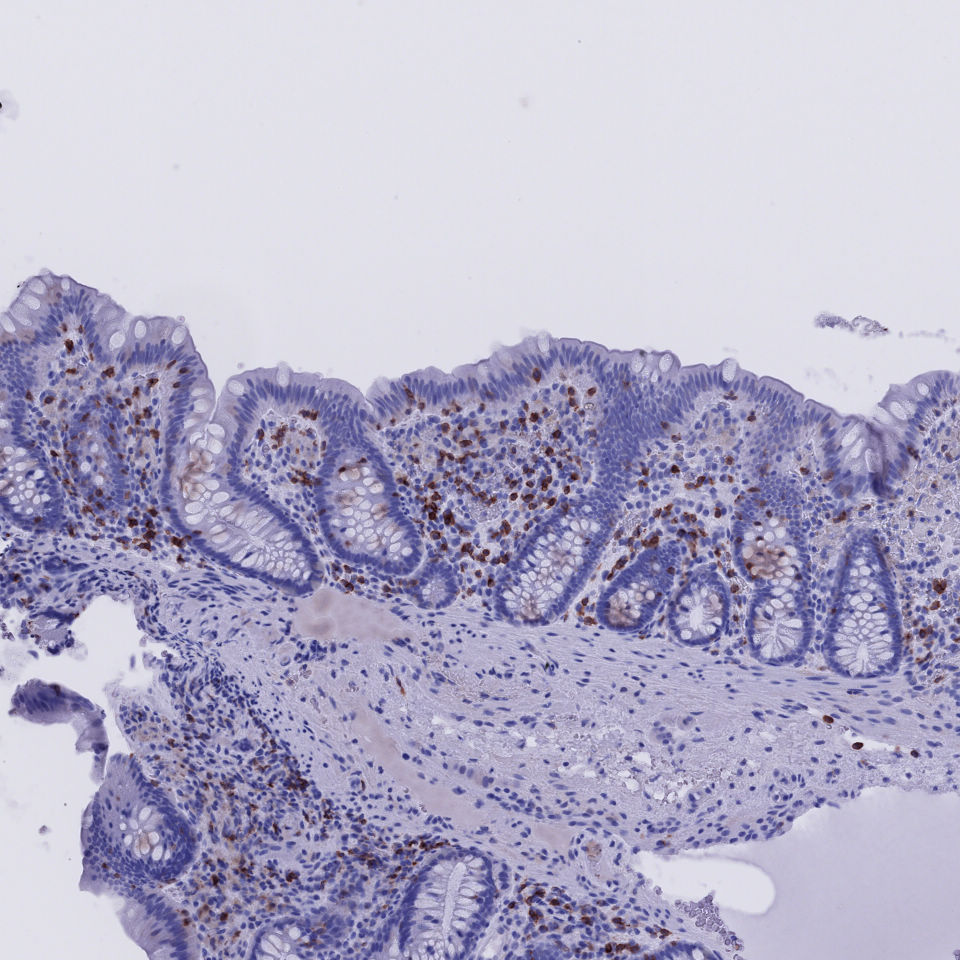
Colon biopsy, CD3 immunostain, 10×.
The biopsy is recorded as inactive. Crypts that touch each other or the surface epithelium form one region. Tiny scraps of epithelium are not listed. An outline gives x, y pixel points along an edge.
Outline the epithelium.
0,507 19,527 40,533 55,530 65,517 63,495 27,418 54,353 74,333 104,368 161,373 161,507 201,554 293,595 320,585 322,568 301,527 244,474 252,431 274,411 298,414 321,434 322,461 312,487 332,551 352,564 405,575 420,559 422,540 402,511 378,432 414,410 511,405 553,379 571,378 600,414 591,441 594,482 548,515 492,587 494,606 510,625 538,627 562,615 596,569 650,446 674,437 706,403 721,397 746,407 752,423 745,453 749,484 731,526 734,562 754,588 747,645 758,663 780,667 801,660 813,636 811,558 802,492 788,471 792,455 812,441 838,499 890,498 911,471 935,415 959,403 959,371 932,370 893,385 877,405 879,414 868,418 841,413 730,358 684,365 668,350 623,350 542,333 450,372 431,366 380,378 366,392 339,378 279,365 235,374 218,393 184,324 164,315 130,316 107,294 46,271 28,278 0,314
93,394 69,422 65,457 74,481 92,508 101,514 114,514 125,507 130,496 122,444 124,417 114,395
46,608 30,618 33,637 48,653 56,655 73,643 70,631 72,616 69,612
441,561 430,562 410,580 405,588 409,596 424,610 440,610 448,607 455,600 459,591 455,573 451,567
678,545 666,542 647,548 609,585 596,609 605,627 617,633 632,633 652,618 665,592 673,585 681,560
705,567 698,568 685,577 676,590 666,615 667,627 672,636 688,647 702,647 712,643 729,624 729,588 718,575
862,527 851,534 839,559 824,649 826,663 836,675 868,681 895,673 902,658 903,630 883,544 874,530
11,699 12,714 36,724 71,725 75,748 91,754 91,775 101,781 81,818 79,885 121,904 117,914 124,931 149,959 200,959 185,910 151,886 172,883 193,861 198,840 188,820 136,757 109,754 103,716 90,700 59,684 34,680
491,859 475,847 447,848 430,858 360,959 466,959 495,911
349,924 329,906 316,907 306,917 275,920 256,932 247,959 315,959 318,952 341,945
518,959 566,959 561,948 551,943 541,943 527,950
719,959 700,942 684,940 670,942 652,953 633,959
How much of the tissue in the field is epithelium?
About 35%.